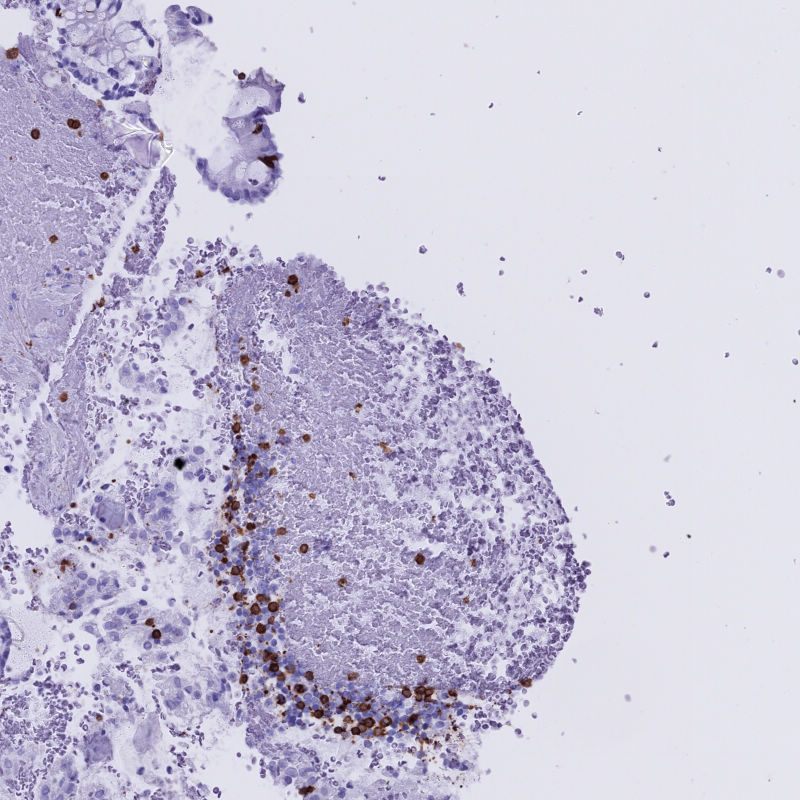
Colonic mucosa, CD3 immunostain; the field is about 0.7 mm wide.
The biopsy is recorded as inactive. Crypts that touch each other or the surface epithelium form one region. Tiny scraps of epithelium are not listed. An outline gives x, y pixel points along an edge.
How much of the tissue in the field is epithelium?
About 10%.
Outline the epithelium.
49,1 60,23 59,62 76,80 106,99 151,92 163,64 155,52 138,52 142,40 153,50 156,40 141,18 124,17 125,0
123,106 121,111 133,117 137,123 140,123 151,131 157,131 160,129 152,117 153,109 149,99 132,99
165,10 163,21 168,41 172,46 187,46 194,42 201,45 209,43 208,37 200,27 211,25 214,22 213,16 208,16 207,12 197,5 188,5 183,9 177,3 173,3
264,72 258,72 247,83 256,92 253,109 242,114 235,111 225,121 235,146 229,163 216,169 209,157 199,157 195,162 203,184 234,204 264,203 283,177 283,155 267,117 281,110 284,87
0,611 0,674 6,670 17,646 11,621
51,563 57,589 49,596 48,606 61,618 78,614 96,600 111,599 120,590 120,579 113,571 97,568 84,558 62,553
85,624 83,631 95,638 98,656 108,662 119,659 127,650 120,645 123,640 132,642 137,636 135,647 139,654 136,659 139,667 149,674 163,668 165,647 186,629 186,621 180,613 137,603 113,607
111,735 98,726 88,726 78,732 57,766 43,779 37,799 123,799 118,789 103,777 115,759
217,659 207,656 197,662 192,672 174,670 163,676 156,686 159,697 182,715 222,706 228,691